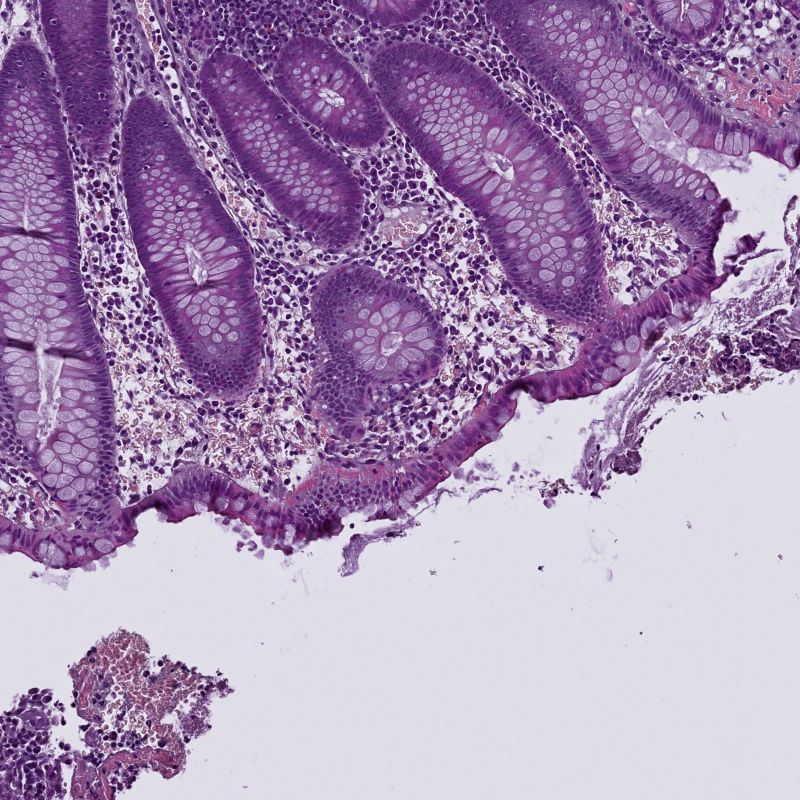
Colon biopsy, H&E, 10×.
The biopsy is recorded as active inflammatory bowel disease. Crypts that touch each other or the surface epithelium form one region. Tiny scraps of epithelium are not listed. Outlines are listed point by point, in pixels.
Epithelium makes up about 50% of the tissue, in 7 regions, 4 cut by the border.
Epithelium:
(799, 125) (749, 125) (711, 107) (624, 27) (610, 0) (484, 0) (505, 43) (587, 136) (611, 177) (690, 245) (680, 276) (626, 304) (608, 287) (602, 232) (568, 157) (489, 76) (419, 42) (388, 46) (370, 62) (377, 99) (333, 46) (317, 37) (294, 38) (274, 69) (278, 89) (336, 141) (363, 150) (384, 136) (382, 103) (442, 186) (475, 215) (523, 299) (555, 322) (580, 329) (583, 344) (569, 367) (515, 380) (451, 437) (398, 466) (352, 470) (324, 463) (271, 501) (193, 464) (175, 471) (152, 496) (123, 507) (116, 394) (83, 289) (66, 133) (45, 57) (30, 37) (20, 38) (0, 73) (0, 454) (32, 472) (63, 521) (57, 529) (33, 529) (0, 513) (0, 550) (55, 570) (83, 568) (130, 543) (139, 532) (137, 518) (149, 510) (174, 525) (214, 514) (226, 525) (251, 527) (265, 546) (280, 551) (333, 535) (351, 514) (368, 521) (403, 516) (499, 438) (517, 415) (522, 393) (547, 405) (615, 387) (669, 329) (691, 321) (720, 282) (715, 249) (731, 206) (708, 174) (641, 135) (637, 110) (653, 111) (701, 154) (745, 159) (755, 153) (791, 172) (799, 167); excluding (42, 356) (61, 362) (57, 382) (60, 395) (57, 400) (58, 411) (56, 424) (49, 436) (45, 435) (45, 426) (39, 418) (39, 408) (43, 393) (41, 385)
(39, 0) (43, 33) (70, 120) (82, 146) (93, 155) (103, 154) (117, 103) (110, 0)
(135, 99) (122, 126) (121, 180) (150, 291) (196, 386) (218, 399) (243, 396) (265, 351) (250, 245) (167, 109)
(215, 53) (203, 64) (200, 88) (242, 168) (315, 244) (335, 252) (353, 244) (363, 195) (346, 164) (308, 134) (250, 63)
(336, 0) (360, 17) (384, 26) (395, 26) (418, 18) (427, 10) (432, 1)
(643, 0) (654, 24) (685, 43) (711, 35) (718, 27) (725, 0)
(345, 265) (322, 280) (311, 302) (316, 346) (307, 401) (335, 438) (351, 443) (365, 433) (375, 397) (439, 371) (447, 335) (413, 289)